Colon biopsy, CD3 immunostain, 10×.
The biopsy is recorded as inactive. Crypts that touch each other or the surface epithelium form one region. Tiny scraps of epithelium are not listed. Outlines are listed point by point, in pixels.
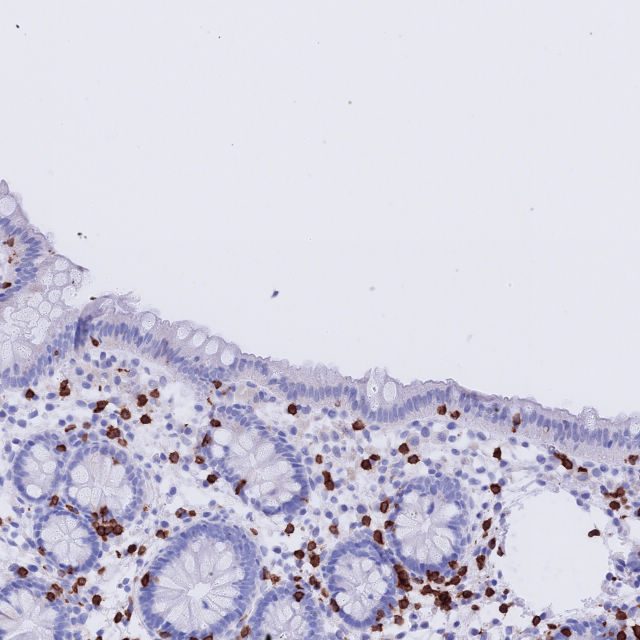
Epithelium:
0,182 0,249 8,264 0,291 0,389 36,387 91,350 127,352 159,365 193,394 206,423 198,429 193,448 200,464 268,519 297,515 310,500 310,482 298,449 274,425 223,400 242,380 289,404 330,405 368,425 394,428 425,417 449,417 577,458 639,463 637,414 602,417 594,408 574,414 532,397 486,394 452,379 404,384 377,368 353,378 323,364 297,366 243,352 236,343 208,336 206,329 187,320 171,322 151,310 138,311 127,294 69,305 63,294 73,288 77,295 84,269 55,249 30,222 22,199 5,180
36,433 12,465 18,493 45,506 33,521 34,547 64,574 88,573 101,556 101,541 129,527 145,505 143,473 129,454 108,444 75,448 54,430; excluding 95,466 103,469 105,465 108,464 113,469 117,467 122,469 122,477 118,487 122,490 127,488 131,493 131,498 128,503 125,505 120,503 117,506 112,506 108,503 108,497 105,494 99,498 97,503 86,503 80,500 79,492 96,482 96,477 93,472
406,480 393,499 385,528 406,568 437,576 464,555 473,502 453,478
0,587 0,639 66,639 70,628 68,609 51,585 36,577 22,576
248,533 203,522 176,535 140,583 144,626 163,639 217,639 247,612 257,585 260,557; excluding 161,578 164,577 168,572 182,571 190,580 195,578 198,583 211,585 213,587 214,593 225,600 227,603 225,605 211,603 206,598 204,598 199,603 199,606 203,611 211,613 214,618 203,623 193,611 193,605 187,595 188,588 186,586 181,588 171,588 162,585
250,620 249,639 326,638 325,622 315,598 298,585 284,584 272,589
352,538 332,551 324,576 335,613 351,627 365,630 392,616 407,588 405,575 375,542
633,638 624,628 612,622 608,616 592,615 589,617 572,618 568,620 546,639
Epithelium makes up about 50% of the tissue, in 8 regions, 5 cut by the border.